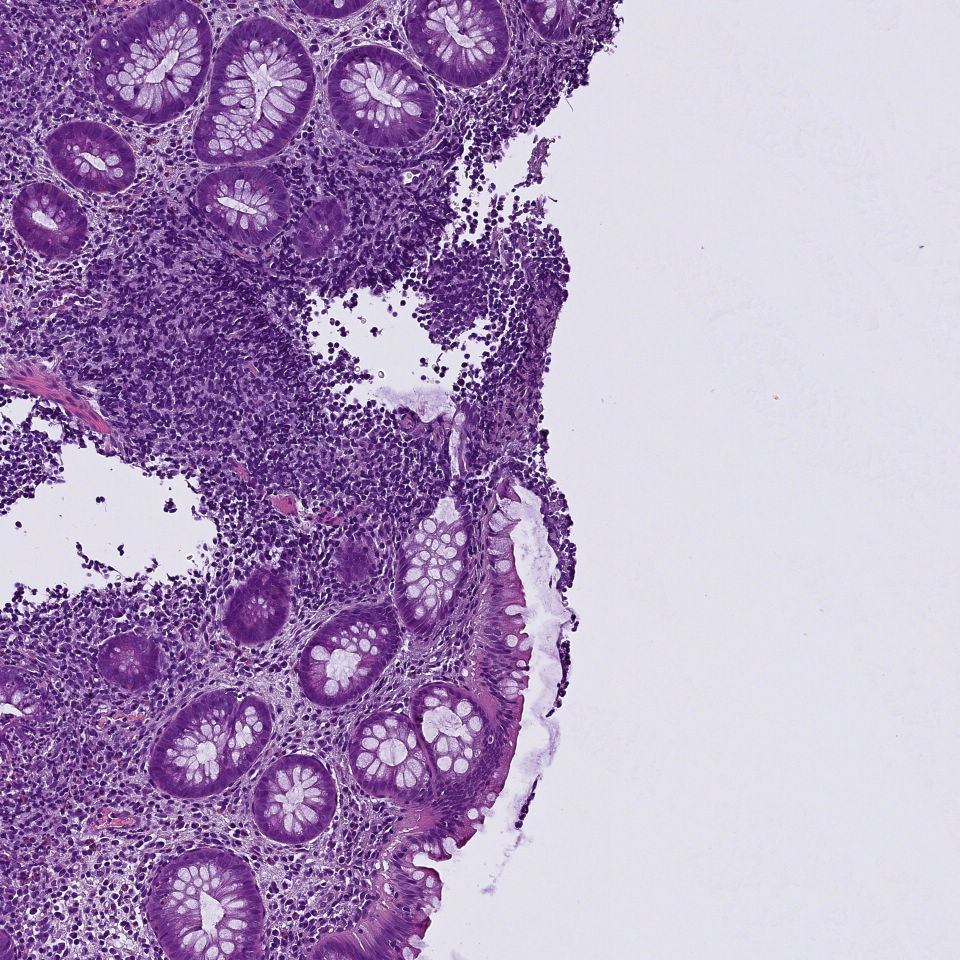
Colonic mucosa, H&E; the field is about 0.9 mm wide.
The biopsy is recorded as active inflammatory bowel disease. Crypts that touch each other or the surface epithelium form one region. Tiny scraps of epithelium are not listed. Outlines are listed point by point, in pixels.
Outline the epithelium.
(0, 22) (0, 73) (13, 63) (16, 48) (13, 36)
(50, 136) (48, 154) (53, 165) (76, 187) (112, 194) (133, 181) (137, 168) (134, 154) (106, 126) (90, 121) (72, 122)
(185, 0) (150, 4) (90, 45) (95, 88) (123, 115) (147, 125) (168, 122) (201, 91) (213, 37) (201, 11)
(265, 17) (242, 22) (222, 44) (208, 105) (193, 135) (194, 150) (203, 162) (230, 166) (201, 182) (197, 189) (200, 214) (231, 238) (253, 246) (269, 241) (282, 229) (290, 204) (281, 181) (249, 163) (277, 153) (303, 124) (316, 89) (313, 64) (299, 39)
(294, 0) (297, 5) (304, 12) (313, 17) (326, 20) (338, 20) (348, 17) (363, 9) (372, 1) (372, 0)
(341, 56) (329, 76) (327, 93) (331, 112) (343, 130) (380, 148) (400, 148) (428, 133) (436, 119) (436, 105) (412, 63) (381, 45) (357, 47)
(413, 0) (408, 10) (408, 38) (419, 58) (439, 76) (469, 88) (492, 78) (503, 66) (510, 35) (495, 0)
(522, 0) (535, 29) (543, 37) (554, 42) (574, 36) (591, 14) (596, 0)
(28, 186) (13, 206) (15, 229) (39, 253) (52, 259) (67, 258) (84, 244) (87, 218) (74, 200) (53, 185)
(332, 200) (325, 199) (318, 202) (305, 216) (299, 227) (297, 235) (298, 248) (310, 258) (322, 256) (341, 236) (346, 226) (346, 215) (339, 205)
(499, 504) (485, 527) (487, 580) (473, 688) (431, 682) (415, 694) (410, 715) (395, 708) (374, 713) (347, 742) (357, 782) (409, 810) (415, 827) (390, 854) (385, 877) (373, 889) (370, 901) (378, 908) (366, 931) (328, 938) (309, 959) (416, 959) (444, 886) (438, 872) (416, 865) (415, 857) (449, 859) (451, 849) (475, 835) (505, 786) (522, 726) (533, 646) (511, 537) (516, 523)
(465, 402) (436, 418) (443, 427) (440, 459) (445, 480) (396, 546) (395, 601) (409, 630) (421, 638) (430, 637) (453, 613) (471, 574) (475, 522) (464, 486) (487, 422) (482, 411)
(507, 476) (495, 486) (493, 490) (496, 497) (502, 500) (509, 500) (511, 502) (517, 503) (521, 500) (521, 498) (514, 488) (516, 483) (515, 480)
(126, 633) (112, 638) (105, 645) (99, 658) (99, 668) (109, 681) (135, 692) (147, 688) (157, 679) (161, 651) (153, 641)
(285, 565) (261, 570) (236, 589) (223, 615) (223, 624) (233, 638) (244, 644) (261, 644) (281, 630) (290, 608) (290, 578)
(391, 607) (348, 609) (309, 641) (300, 657) (299, 683) (312, 702) (326, 708) (348, 704) (378, 679) (402, 643)
(358, 543) (347, 544) (337, 554) (338, 571) (344, 579) (350, 582) (366, 577) (373, 563) (369, 551)
(11, 666) (0, 666) (0, 706) (9, 705) (20, 713) (0, 712) (0, 766) (33, 747) (47, 733) (53, 720) (53, 707) (46, 690) (24, 671)
(266, 703) (225, 690) (193, 702) (152, 752) (152, 779) (183, 799) (221, 792) (250, 769) (269, 742) (273, 721)
(292, 754) (272, 765) (260, 779) (253, 813) (265, 835) (300, 845) (329, 825) (338, 794) (332, 775) (315, 757)
(157, 876) (148, 916) (171, 959) (262, 959) (265, 908) (252, 871) (239, 857) (201, 848); excluding (203, 893) (214, 899) (223, 911) (223, 915) (214, 924) (214, 930) (210, 932) (204, 929) (204, 920) (202, 916) (202, 908) (204, 905) (202, 902)
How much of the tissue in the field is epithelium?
About 30%.